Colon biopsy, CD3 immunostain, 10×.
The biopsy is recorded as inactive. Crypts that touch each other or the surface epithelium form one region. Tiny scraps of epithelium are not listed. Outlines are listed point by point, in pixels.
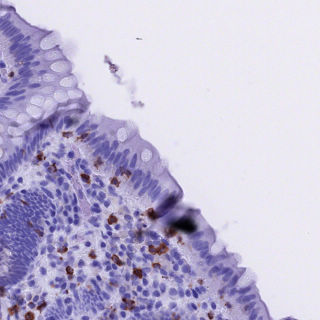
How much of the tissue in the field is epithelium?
About 55%.
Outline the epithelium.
0,0 0,46 12,69 0,96 0,186 52,138 72,140 114,187 181,243 232,319 273,319 255,277 183,200 159,151 130,123 93,112 56,33 32,25
42,185 18,193 0,213 0,319 2,295 32,272 48,220 57,209 51,190
115,286 105,278 95,279 53,302 48,307 46,319 76,319 81,315 103,311 110,303